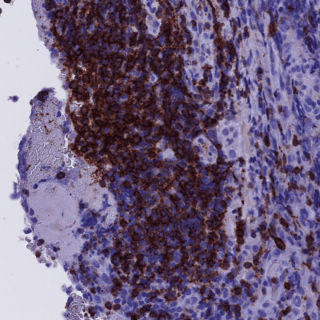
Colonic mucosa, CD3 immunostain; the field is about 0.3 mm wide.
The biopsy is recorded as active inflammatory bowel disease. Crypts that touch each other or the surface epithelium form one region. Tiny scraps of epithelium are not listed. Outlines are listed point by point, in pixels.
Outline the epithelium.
There is no epithelium in this field.